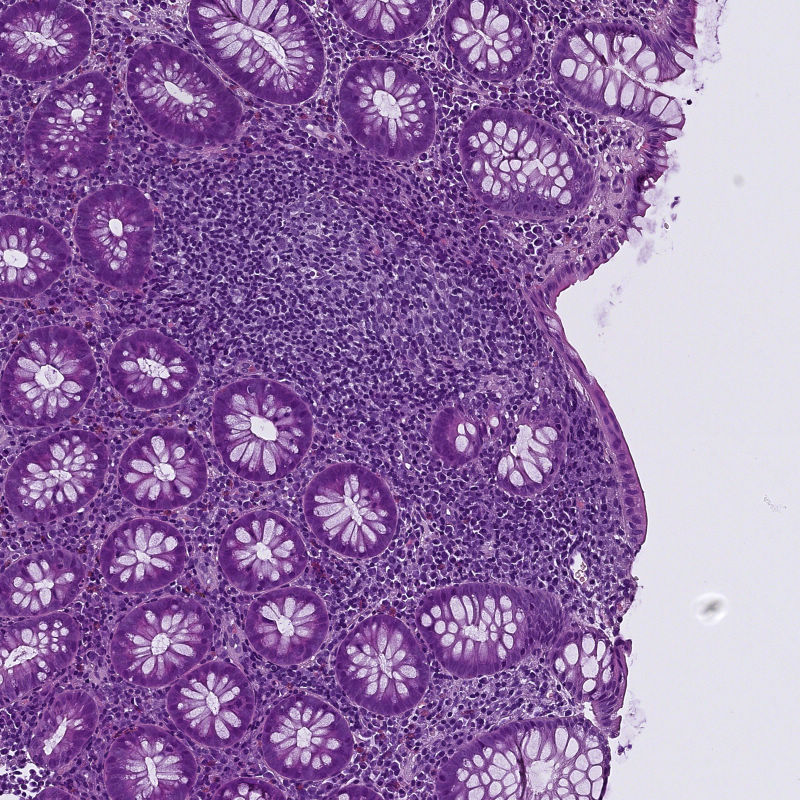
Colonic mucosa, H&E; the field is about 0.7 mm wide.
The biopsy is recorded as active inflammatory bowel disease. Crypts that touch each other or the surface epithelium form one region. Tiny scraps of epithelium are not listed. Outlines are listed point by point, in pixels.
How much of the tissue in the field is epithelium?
About 45%.
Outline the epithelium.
3,14 0,66 11,74 35,82 57,77 77,67 88,54 90,26 68,4 27,0
99,73 84,74 53,91 29,125 30,157 54,181 71,181 108,159 114,95
136,54 127,69 127,91 155,131 190,147 211,148 236,137 241,107 210,69 162,42
191,1 189,21 198,42 246,90 286,105 315,93 326,57 309,15 295,0
333,0 350,27 379,41 394,41 417,32 433,6 433,0
358,62 345,76 339,112 355,138 379,156 407,160 426,150 436,128 436,108 427,83 402,64 383,59
456,0 445,21 445,38 455,58 483,80 498,83 519,75 534,51 525,22 500,0
465,124 460,137 464,175 494,210 527,220 555,220 589,202 597,183 593,168 548,124 497,107 485,107
702,0 673,0 655,31 616,21 583,23 563,36 552,59 554,79 570,98 602,116 629,120 643,134 639,163 626,174 625,206 618,226 606,238 593,239 579,249 531,297 546,339 573,372 602,417 615,457 627,539 633,554 644,544 648,532 645,493 628,442 604,390 567,339 557,313 557,299 562,292 588,279 620,250 623,240 628,239 631,231 641,230 638,220 645,217 651,205 648,193 656,187 669,167 670,155 666,143 676,140 686,123 683,109 676,99 658,88 684,72 678,56 688,56 696,46 698,8
7,216 0,218 0,296 25,299 45,290 62,274 70,251 49,225
115,185 96,192 80,205 75,239 97,278 130,289 139,285 148,271 156,218 139,191
70,329 38,329 12,356 1,378 0,402 15,423 27,428 58,425 89,397 97,375 95,360 84,339
138,331 123,339 109,360 113,384 132,404 145,409 178,402 197,383 195,359 156,332
246,379 218,394 212,415 213,436 222,459 235,473 254,482 269,482 299,465 311,443 312,418 306,405 288,388 266,379; excluding 251,418 258,417 270,422 276,430 276,437 273,440 268,440 254,433 252,431
101,439 68,430 24,453 5,483 12,510 27,521 43,523 85,506 106,475 109,456
176,429 151,430 125,453 118,483 134,504 169,510 195,501 204,491 208,470 201,448
256,511 227,530 219,561 227,577 244,591 269,591 247,614 245,633 254,648 276,663 297,664 309,659 324,641 329,617 322,601 309,591 280,588 304,570 307,552 287,520
335,465 306,492 307,520 318,538 337,552 358,559 375,556 389,544 397,525 391,494 367,469
500,403 478,397 459,398 439,413 432,427 433,448 442,458 458,466 479,457 483,448 505,431 508,415
557,427 545,422 522,420 492,467 490,474 493,480 517,495 530,495 545,487 558,471 565,454 566,438
64,551 28,556 0,576 0,612 23,618 0,631 0,709 27,693 42,694 45,709 29,752 52,769 83,749 98,718 92,698 56,687 57,673 80,642 78,625 59,610 77,597 85,576 79,560
167,523 138,519 113,532 101,552 101,570 107,581 118,589 139,593 174,580 183,570 187,552 180,533
132,612 118,626 111,645 118,673 149,688 175,680 167,706 179,728 199,743 221,748 242,737 255,711 247,678 223,663 194,668 213,639 208,613 199,604 177,597
377,615 360,623 344,639 335,668 340,684 353,701 376,713 395,716 419,703 430,672 410,630 395,617
432,593 416,624 446,669 468,679 544,653 558,681 575,700 590,705 596,721 577,715 501,725 442,767 436,781 439,798 603,799 611,772 609,740 621,730 618,711 624,705 633,643 612,642 599,630 578,626 554,597 467,583
114,744 106,761 106,787 112,799 186,799 197,775 195,760 165,730 139,726
299,693 285,698 270,712 263,729 262,752 270,767 281,775 299,781 317,781 347,765 354,740 335,709 319,698
213,798 285,799 283,794 278,789 262,780 255,778 236,779 226,784
327,798 327,799 383,799 376,792 364,786 346,786 334,791